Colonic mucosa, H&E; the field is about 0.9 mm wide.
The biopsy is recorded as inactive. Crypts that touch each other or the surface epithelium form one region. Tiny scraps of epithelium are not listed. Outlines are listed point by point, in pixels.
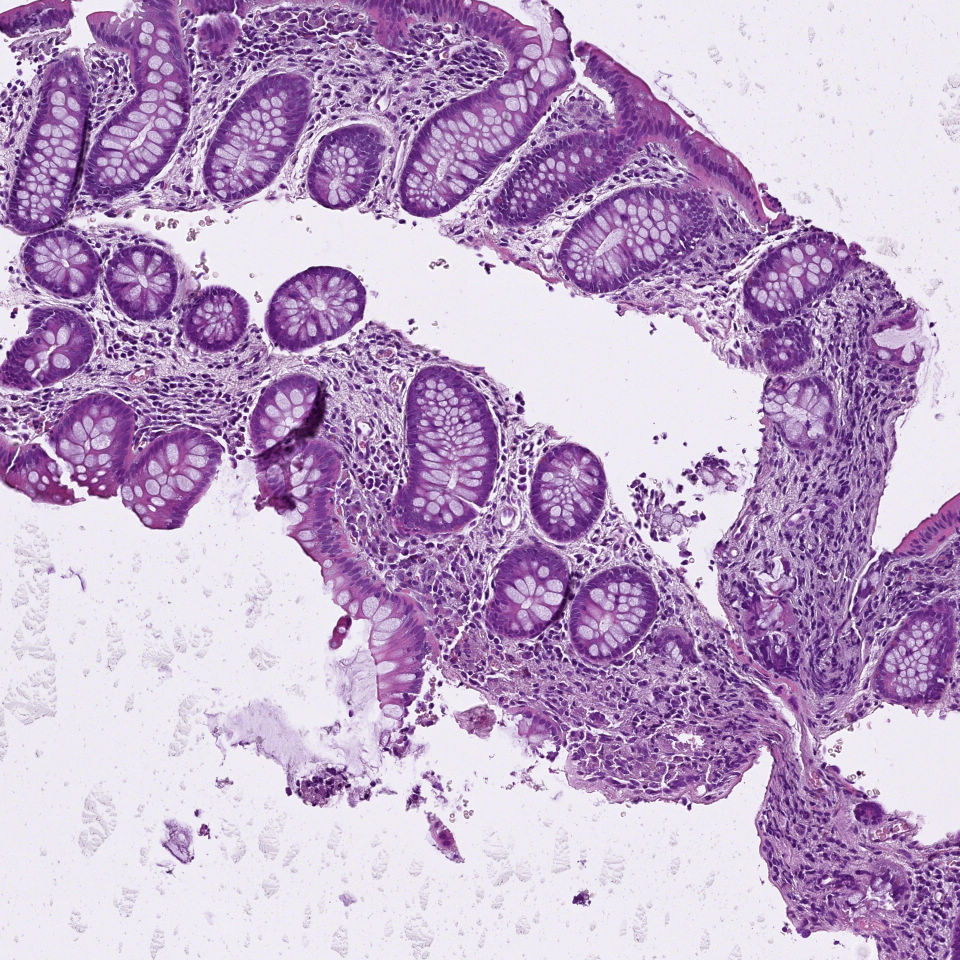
Epithelium:
80,0 39,0 0,14 0,31 13,38 28,31 62,27 74,16 71,1
7,211 15,229 30,237 21,256 30,277 59,297 86,296 101,274 98,256 79,235 59,227 72,209 82,176 91,197 114,202 147,185 169,162 192,108 178,12 208,16 198,40 218,57 229,51 239,21 250,11 294,3 344,4 369,15 377,40 391,50 402,46 412,22 460,25 507,56 509,69 503,78 437,112 415,137 398,193 403,208 416,217 440,216 482,185 527,140 551,101 575,81 572,62 578,58 585,66 583,74 609,95 613,111 599,131 560,137 525,158 490,209 497,224 535,224 608,178 649,144 663,146 701,182 725,191 768,232 780,232 794,219 766,191 765,183 755,184 733,153 695,129 643,80 591,43 573,44 559,10 549,10 551,38 546,43 535,26 483,0 136,0 133,17 124,22 111,11 90,14 86,21 96,42 129,58 136,94 103,127 86,160 93,111 87,72 72,56 53,65 40,87
301,75 265,76 222,120 203,165 203,179 219,201 227,204 250,198 281,172 311,110 312,92
374,126 346,126 320,142 308,168 307,188 324,208 343,211 369,194 386,149 384,135
132,245 121,249 109,262 105,283 119,310 134,320 149,323 163,317 178,291 178,270 174,258 164,250
712,198 688,186 621,190 573,224 558,261 567,278 587,293 619,290 687,256 716,234 720,223
861,248 829,232 814,232 783,243 768,253 744,283 745,308 766,325 798,314 862,266
94,329 70,309 37,308 29,318 25,335 14,343 0,367 0,383 9,389 26,391 70,376 91,356 96,340
211,285 197,290 184,316 184,329 195,346 217,353 235,346 244,336 250,309 246,300 236,291 221,285
289,374 265,390 250,419 258,486 266,503 291,521 290,537 319,565 333,602 345,612 330,646 342,644 354,620 370,624 367,642 375,663 393,666 377,676 380,709 401,725 437,644 421,606 388,589 351,545 335,513 339,454 316,438 327,410 326,392 308,374
351,272 313,266 287,280 275,292 265,318 275,344 298,352 335,340 360,322 367,293
443,366 423,369 407,391 408,479 395,503 400,525 429,535 460,530 478,515 500,460 483,396
805,327 791,324 761,337 759,356 771,373 788,373 802,367 809,360 814,342
818,376 790,380 780,377 763,391 765,423 798,453 823,447 838,424 837,399 831,386
910,305 895,316 882,318 875,322 867,336 866,346 870,355 888,367 914,372 925,361 926,350 923,346 916,342 898,346 879,342 880,337 904,333 917,326 921,317 918,309
0,436 1,483 32,500 65,504 74,493 61,482 59,458 71,481 100,498 119,495 124,506 152,530 169,531 183,525 209,488 223,453 207,433 188,428 165,435 135,457 134,414 109,393 92,394 67,412 47,440 55,458 40,444 22,445
577,443 563,443 541,459 529,493 535,521 548,537 561,543 579,540 587,533 607,502 609,486 602,463
959,493 903,539 894,550 897,557 919,557 932,554 959,532
486,610 491,629 515,641 537,636 568,612 569,635 578,653 606,664 646,634 657,617 659,597 645,573 622,565 593,577 574,598 564,559 546,546 527,544 499,566
650,641 649,651 667,666 680,670 692,667 698,662 692,641 674,628 663,629
775,553 766,565 747,564 738,570 727,570 720,582 750,653 761,664 781,673 793,669 802,647 798,619 791,605 798,579 790,562
954,600 942,598 915,611 898,627 871,680 881,697 913,707 927,707 943,697 958,641
511,709 510,714 519,736 535,753 539,753 540,749 544,747 544,742 549,741 555,747 546,756 548,759 554,760 564,741 559,726 539,709 531,707
431,817 429,819 430,831 437,849 444,854 448,854 453,862 462,863 463,858 458,850 453,833 439,818
854,810 854,817 856,820 866,826 877,826 886,818 881,805 876,802 861,801
876,861 871,866 865,880 865,888 869,893 887,894 895,901 900,901 907,889 907,877 903,868 889,859
Epithelium makes up about 40% of the tissue, in 26 regions, 6 cut by the border.